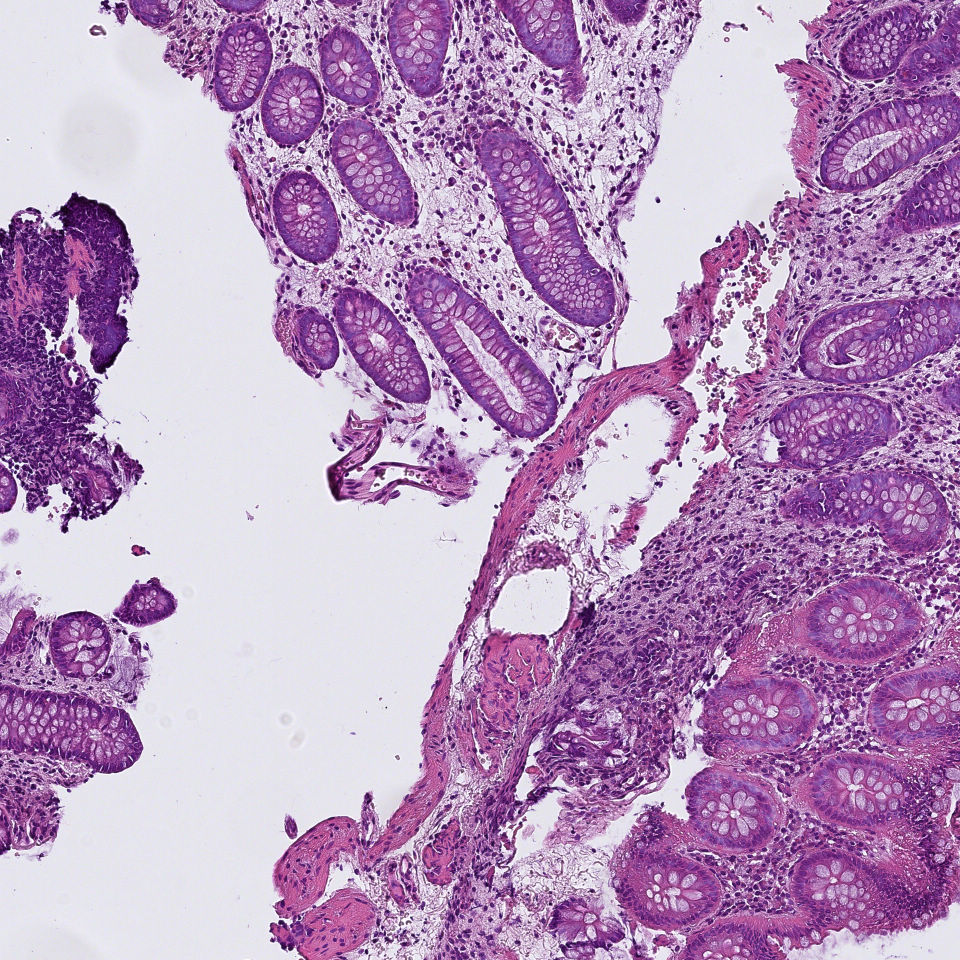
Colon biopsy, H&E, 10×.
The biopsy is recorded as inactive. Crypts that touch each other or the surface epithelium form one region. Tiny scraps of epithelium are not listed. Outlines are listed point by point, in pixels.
Epithelium makes up about 35% of the tissue, in 32 regions, 17 cut by the border.
Epithelium:
134,16 142,23 162,27 181,12 186,0 129,0
229,26 217,43 211,80 220,106 237,113 251,107 262,93 260,112 267,134 283,147 308,140 326,106 316,76 306,67 289,65 270,77 274,53 267,32 249,21
213,0 223,9 237,14 248,14 259,10 264,5 266,0
330,31 318,46 319,69 328,92 354,107 374,102 382,83 371,51 348,29
341,123 330,154 343,185 368,213 393,224 407,223 417,215 419,200 388,140 368,121
393,0 388,18 389,53 401,79 416,95 431,97 444,81 454,24 449,0
489,124 476,152 524,277 568,321 584,328 606,324 615,311 615,286 588,249 565,193 526,139 500,120
495,0 523,47 559,72 563,95 579,101 586,85 573,0
603,0 611,15 618,22 634,29 643,20 650,4 650,0
959,96 945,91 897,98 860,114 828,143 820,160 824,186 842,195 859,194 959,134
959,2 927,11 903,3 873,15 841,47 843,70 869,81 900,67 907,84 917,86 956,69
294,171 281,179 272,195 274,223 294,254 307,262 322,264 337,252 342,226 331,196 320,180 312,174
959,153 927,174 901,199 886,220 891,232 911,235 959,223
0,371 0,429 18,419 27,402 24,387 15,377
296,317 295,334 301,349 322,372 333,368 339,358 339,331 359,367 384,392 409,405 430,398 430,375 415,342 392,311 372,294 346,289 333,310 335,324 315,309
421,267 407,286 409,307 466,393 512,436 533,441 546,433 559,402 545,373 486,305 445,274; excluding 460,324 464,325 479,340 482,349 498,363 503,372 508,377 509,382 517,390 522,402 519,409 516,409 510,403 507,395 498,384 496,379 483,368 476,355 463,339 460,333
959,298 895,298 829,310 802,337 797,364 806,378 830,385 894,377 959,342
959,376 938,390 938,398 943,407 959,414
0,463 0,514 8,512 15,504 18,486 12,473
77,452 74,456 71,474 81,488 80,495 83,501 89,506 101,507 116,500 120,496 120,490 111,472 91,461 82,451
774,411 769,427 781,459 820,474 781,503 787,519 811,527 876,524 892,548 912,555 933,551 946,539 947,503 923,474 887,470 834,476 836,465 897,433 889,405 864,393 820,391 792,398
31,608 22,608 15,616 5,641 0,644 0,659 18,654 25,648 36,618 36,613
71,612 53,624 50,653 63,676 90,682 103,676 111,658 113,639 97,615 89,611
175,598 156,580 137,584 125,597 120,607 120,617 139,628 168,618 175,611
770,563 766,561 759,563 744,572 730,588 727,594 728,600 733,603 739,600 754,583 771,571 772,567
922,614 904,591 878,577 864,576 831,588 811,601 798,616 801,642 824,659 869,664 915,639
0,683 0,751 85,765 103,774 130,768 140,758 143,745 126,711 73,693
764,782 715,764 700,771 686,789 687,821 662,812 662,802 644,805 639,825 632,827 610,864 611,886 621,907 645,926 664,931 712,913 722,894 718,881 670,849 699,840 724,851 765,845 776,828 778,802
959,660 898,674 873,693 871,723 883,740 907,750 904,760 838,754 800,788 808,808 827,822 890,831 894,859 812,853 792,879 796,915 719,921 696,932 679,959 789,959 789,951 823,946 834,932 881,935 947,915 959,897 959,841 946,823 959,770
698,721 701,744 709,753 777,751 802,743 812,733 819,709 796,681 737,672 727,674 709,691
0,806 0,856 11,848 15,840 12,824
572,896 553,909 549,930 560,944 563,959 597,959 598,952 609,951 625,937 623,924 613,915 605,916 595,899